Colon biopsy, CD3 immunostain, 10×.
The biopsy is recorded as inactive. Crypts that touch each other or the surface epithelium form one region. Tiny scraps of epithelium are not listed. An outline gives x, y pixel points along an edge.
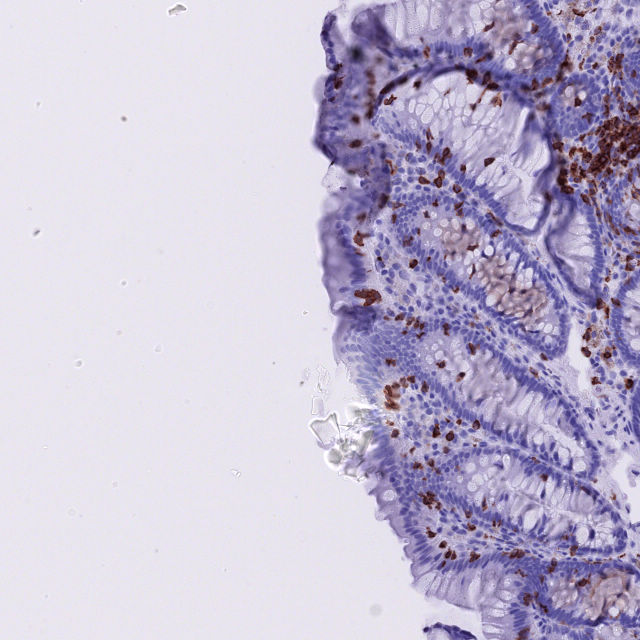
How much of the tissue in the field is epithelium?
About 75%.
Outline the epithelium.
(330, 16) (314, 144) (341, 184) (318, 223) (333, 358) (375, 406) (352, 411) (367, 429) (343, 470) (366, 480) (413, 586) (480, 619) (480, 636) (440, 622) (426, 639) (639, 639) (639, 569) (615, 558) (629, 535) (594, 485) (604, 459) (584, 419) (480, 332) (405, 316) (362, 244) (394, 186) (387, 137) (492, 213) (443, 191) (402, 194) (386, 219) (398, 248) (534, 354) (564, 358) (568, 303) (517, 237) (552, 218) (553, 267) (575, 299) (602, 304) (598, 215) (584, 187) (559, 179) (553, 149) (592, 128) (601, 86) (574, 73) (537, 117) (523, 92) (566, 63) (540, 0) (387, 1) (358, 11) (348, 38); excluding (437, 515) (443, 507) (447, 507) (466, 518) (478, 519) (531, 544) (567, 552) (571, 557) (543, 559) (523, 550) (489, 550) (468, 555) (445, 549) (437, 540) (434, 530); excluding (397, 388) (426, 389) (455, 418) (490, 435) (500, 444) (471, 446) (439, 459) (427, 457) (398, 429) (392, 408)
(639, 41) (627, 53) (622, 62) (622, 75) (626, 89) (637, 98) (639, 98)
(639, 161) (607, 193) (604, 219) (609, 231) (639, 243)
(639, 270) (618, 289) (607, 334) (614, 339) (626, 362) (639, 375) (639, 385) (630, 404) (631, 428) (639, 444)